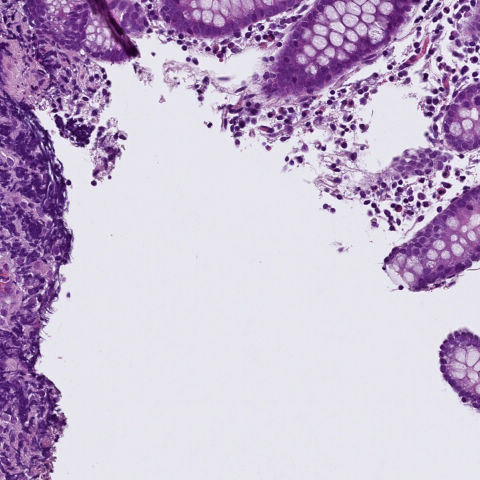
Colon biopsy, H&E, 10×.
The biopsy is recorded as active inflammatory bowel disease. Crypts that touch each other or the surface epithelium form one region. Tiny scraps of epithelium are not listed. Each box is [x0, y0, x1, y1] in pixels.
Epithelium makes up about 30% of the tissue, in 7 regions, 6 cut by the border.
Epithelium:
[25, 0, 146, 64]
[161, 0, 305, 39]
[262, 0, 421, 99]
[442, 83, 479, 153]
[384, 184, 479, 292]
[390, 149, 449, 176]
[439, 330, 479, 410]